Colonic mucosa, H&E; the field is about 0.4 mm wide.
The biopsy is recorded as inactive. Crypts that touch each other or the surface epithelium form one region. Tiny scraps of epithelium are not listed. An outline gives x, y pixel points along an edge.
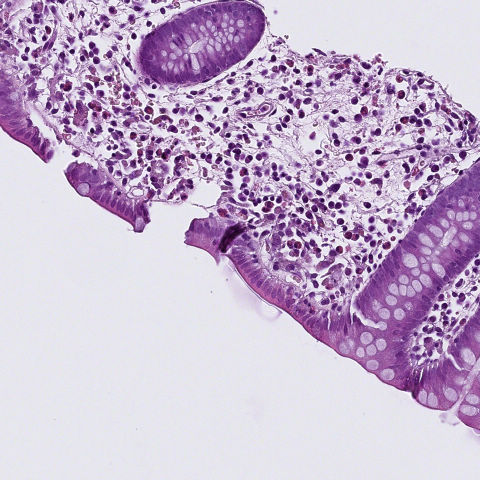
Epithelium:
(0, 66) (0, 127) (43, 161) (49, 161) (54, 155) (51, 141) (31, 119) (13, 77)
(266, 18) (245, 1) (203, 4) (153, 30) (139, 49) (138, 64) (166, 85) (206, 82) (251, 53) (263, 36)
(68, 168) (66, 177) (78, 194) (123, 219) (136, 231) (142, 231) (150, 222) (147, 204) (88, 163) (74, 163)
(479, 432) (479, 301) (445, 357) (423, 367) (410, 361) (412, 337) (438, 295) (479, 253) (479, 160) (427, 208) (343, 313) (318, 307) (278, 277) (245, 226) (212, 216) (190, 224) (188, 245) (228, 259) (261, 298) (423, 407) (454, 410)
Epithelium makes up about 30% of the tissue, in 4 regions, 3 cut by the border.